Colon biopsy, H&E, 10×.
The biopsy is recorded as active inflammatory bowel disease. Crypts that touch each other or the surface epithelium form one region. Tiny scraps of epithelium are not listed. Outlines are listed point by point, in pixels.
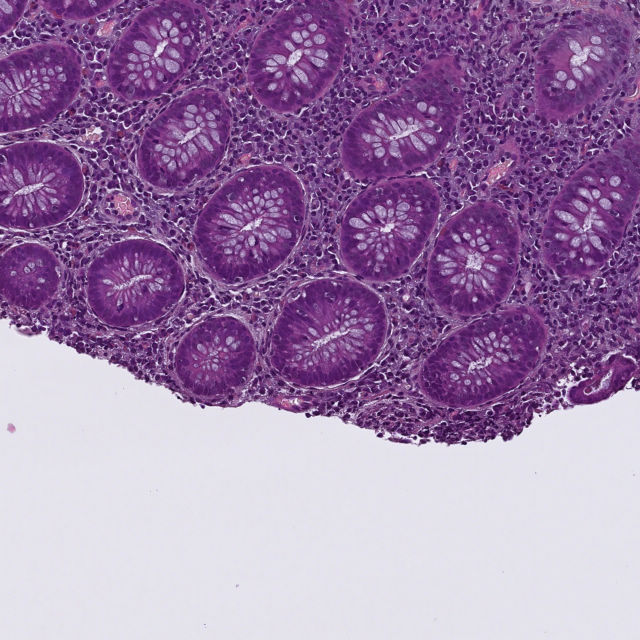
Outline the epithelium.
71,50 44,44 0,62 0,133 49,122 72,101 82,78 80,62
28,0 0,0 0,36 18,21
42,0 49,11 71,20 90,18 119,0
203,10 186,0 166,0 137,17 107,66 113,90 138,101 178,85 199,54 207,26
218,94 189,93 149,127 138,150 138,169 145,180 171,191 202,178 220,162 232,117
338,0 300,0 257,39 248,77 259,99 284,113 314,100 336,74 351,24
449,59 430,66 352,123 342,144 349,170 364,178 386,177 436,158 452,137 462,109 460,79
639,0 589,8 549,39 536,62 537,106 543,115 578,111 618,77 631,59
26,244 12,249 0,260 0,292 16,306 37,308 57,290 59,265 44,247
71,153 41,142 0,150 0,224 37,229 72,212 81,200 84,179
150,240 119,243 89,269 88,300 96,314 113,327 123,329 154,320 183,293 184,275 179,263 168,250
290,172 271,165 244,171 204,209 195,236 210,275 230,284 267,274 291,253 303,228 305,200
427,182 412,179 387,183 367,191 349,207 340,244 352,270 383,282 402,274 413,263 434,228 440,208 439,196
496,205 474,205 441,232 429,262 428,284 446,311 479,314 510,291 520,236 510,215
638,135 581,170 554,202 542,250 558,273 595,272 622,240 639,197
234,319 206,320 177,351 176,373 184,387 197,396 226,396 243,388 251,377 255,343 248,329
364,286 315,281 284,306 272,334 271,361 285,378 305,387 331,386 356,376 376,358 388,319 378,297
546,329 526,306 477,321 454,333 431,355 417,377 420,388 431,400 446,406 470,408 491,401 535,368 545,347
634,363 627,356 613,354 593,375 572,385 566,394 575,404 576,399 605,399 627,384 635,372
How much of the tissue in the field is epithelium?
About 45%.